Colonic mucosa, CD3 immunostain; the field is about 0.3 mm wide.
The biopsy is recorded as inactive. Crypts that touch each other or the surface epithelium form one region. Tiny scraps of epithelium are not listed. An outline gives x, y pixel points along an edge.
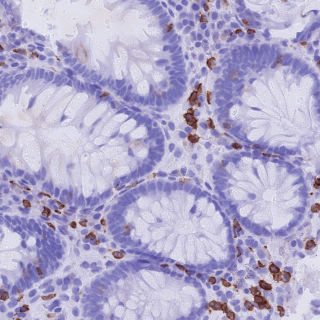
Epithelium:
160,0 104,0 122,17 138,11 156,32 129,43 118,39 102,58 93,57 80,32 54,42 55,64 0,69 0,108 9,96 17,103 26,97 31,113 39,96 53,90 48,108 32,121 37,167 24,158 22,130 0,121 0,169 64,206 93,208 157,166 165,136 131,107 167,110 180,102 188,83 181,39; excluding 46,126 49,125 52,128 74,127 89,146 86,153 88,156 99,154 106,150 112,151 109,156 102,157 95,166 89,162 86,164 86,170 92,185 89,188 86,188 82,183 82,172 78,163 71,158 67,158 57,150 50,150 50,144 42,134; excluding 86,96 85,100 81,103 72,117 66,113 67,108 64,108 55,120 50,123 48,122 49,111 63,102 70,103 78,94 84,94
0,0 1,14 11,30 30,42 50,42 48,36 22,24 22,0
306,60 265,42 237,44 220,59 214,113 243,149 215,163 212,192 151,180 117,198 107,228 129,257 86,288 87,319 202,319 210,309 203,279 235,262 237,224 268,239 301,225 308,170 319,175 319,75; excluding 310,81 303,104 292,115 284,113 274,120 257,100 258,86 268,88 270,81 280,83 287,90 290,90 293,84 300,87 306,79
232,2 233,13 245,25 254,29 290,29 296,21 303,20 305,25 296,35 301,41 309,39 319,30 319,7 312,6 308,0 233,0
0,213 0,255 4,253 5,261 9,258 14,263 11,268 2,267 0,258 0,302 51,279 62,265 66,247 52,228 32,218
Epithelium makes up about 65% of the tissue, in 5 regions, 5 cut by the border.